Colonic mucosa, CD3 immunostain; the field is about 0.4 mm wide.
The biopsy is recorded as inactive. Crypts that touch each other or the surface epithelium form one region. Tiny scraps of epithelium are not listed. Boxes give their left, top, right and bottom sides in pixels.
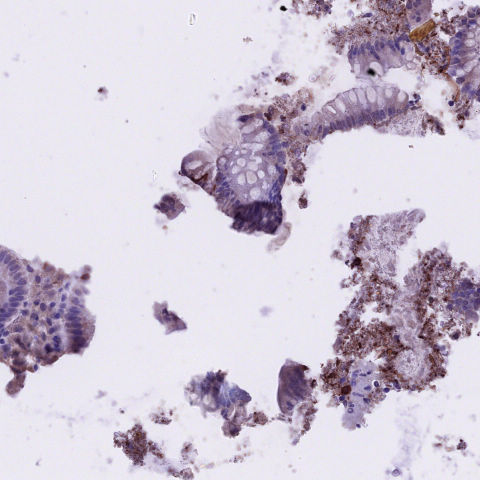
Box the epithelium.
left=181, top=109, right=287, bottom=232
left=298, top=35, right=426, bottom=140
left=405, top=0, right=431, bottom=25
left=448, top=7, right=479, bottom=103
left=0, top=245, right=28, bottom=330
left=65, top=266, right=95, bottom=353
left=153, top=301, right=187, bottom=333
left=184, top=372, right=252, bottom=424
left=276, top=362, right=314, bottom=417
left=448, top=279, right=479, bottom=321
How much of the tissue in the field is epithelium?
About 30%.